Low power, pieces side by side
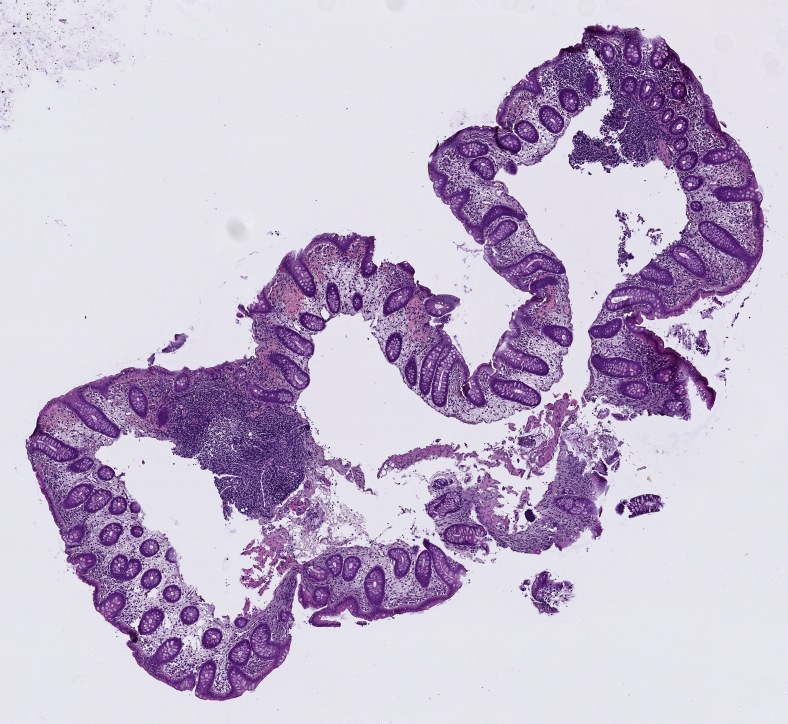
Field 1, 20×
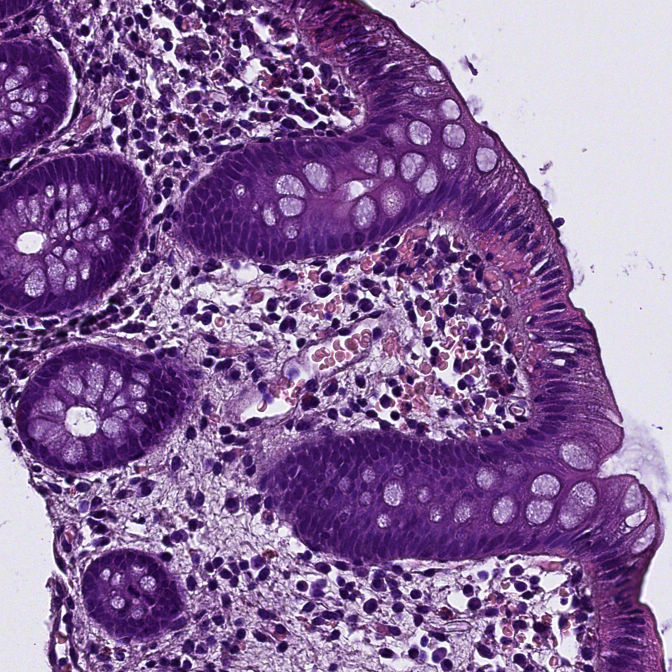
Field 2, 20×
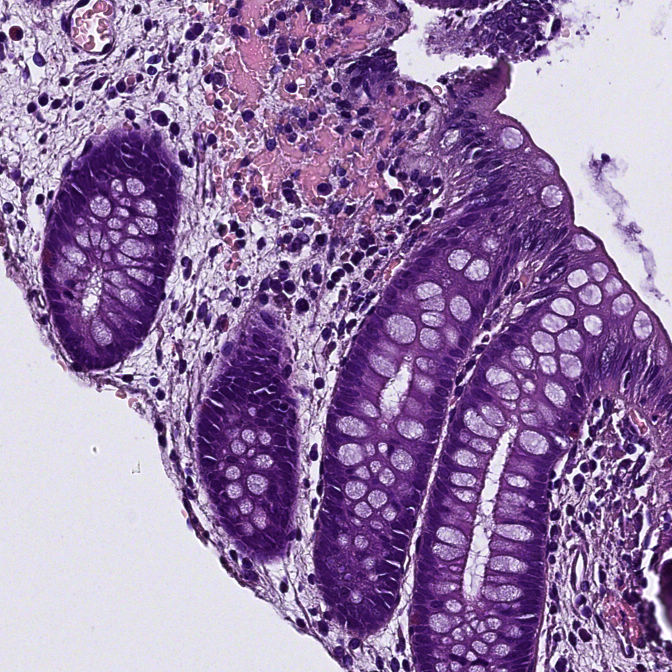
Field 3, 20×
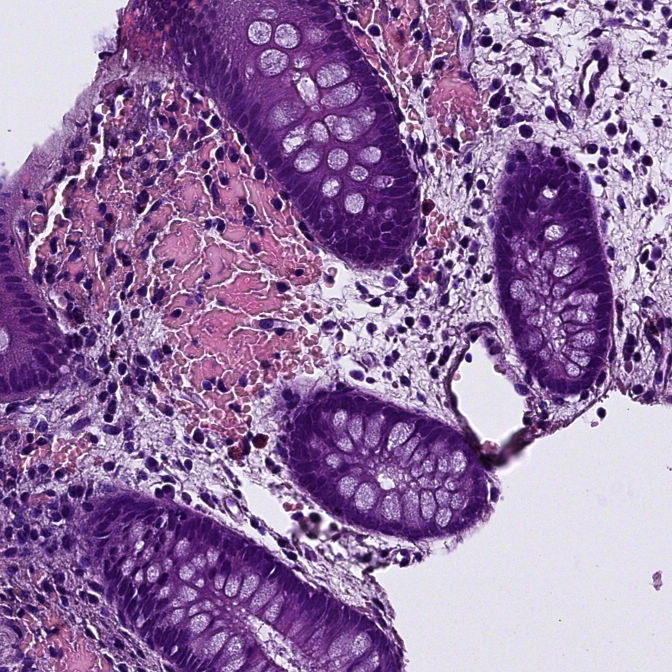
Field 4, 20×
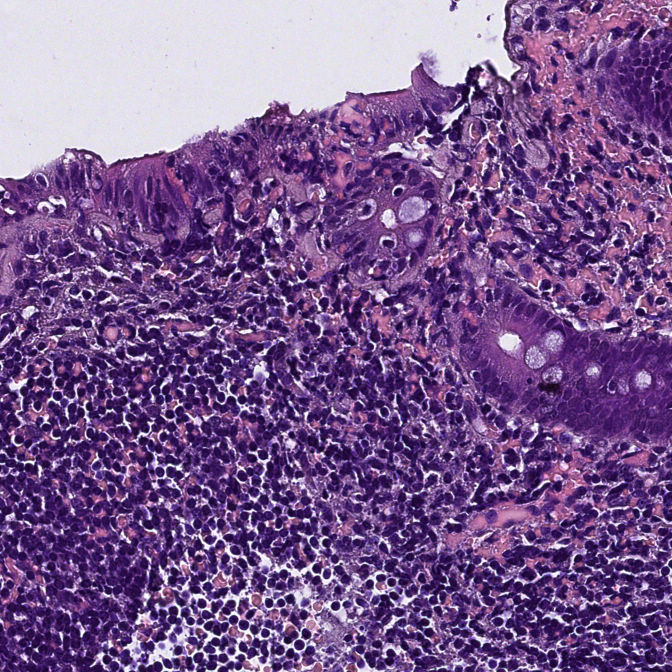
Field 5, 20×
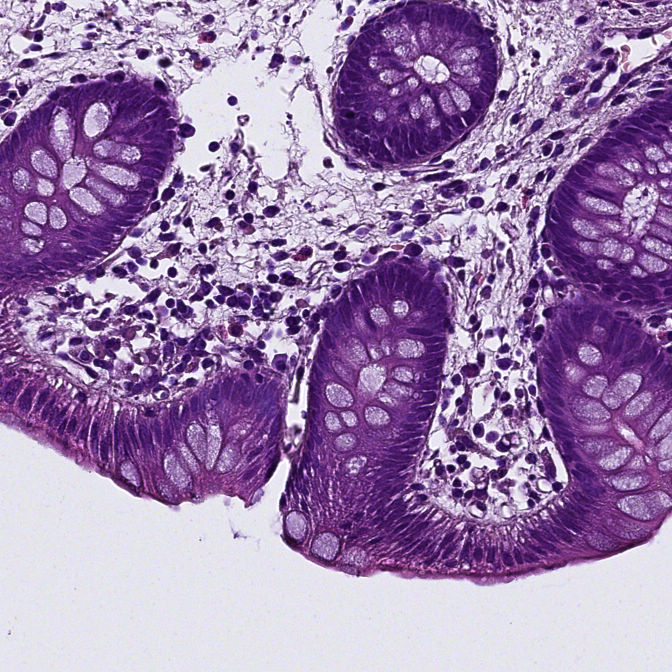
Colon biopsy, hematoxylin and eosin, low and high power.
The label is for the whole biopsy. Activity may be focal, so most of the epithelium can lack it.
Inactive: the epithelium is free of neutrophils.